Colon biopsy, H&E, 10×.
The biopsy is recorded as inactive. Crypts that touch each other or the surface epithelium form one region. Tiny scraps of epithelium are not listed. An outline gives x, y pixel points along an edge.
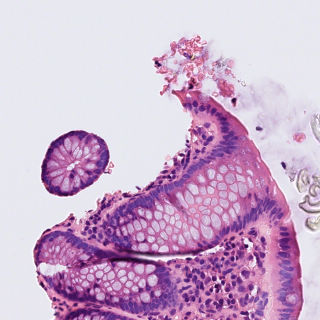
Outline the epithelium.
221,104 196,90 177,93 183,108 212,130 214,143 179,177 154,185 106,219 102,231 111,250 69,230 48,232 37,242 38,275 64,299 84,305 62,319 133,319 116,311 141,316 175,304 178,289 163,259 197,256 254,226 269,231 269,319 299,319 305,299 290,208 246,128
94,133 74,130 50,145 41,168 41,180 50,193 71,197 99,179 110,152 106,142
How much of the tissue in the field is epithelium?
About 55%.